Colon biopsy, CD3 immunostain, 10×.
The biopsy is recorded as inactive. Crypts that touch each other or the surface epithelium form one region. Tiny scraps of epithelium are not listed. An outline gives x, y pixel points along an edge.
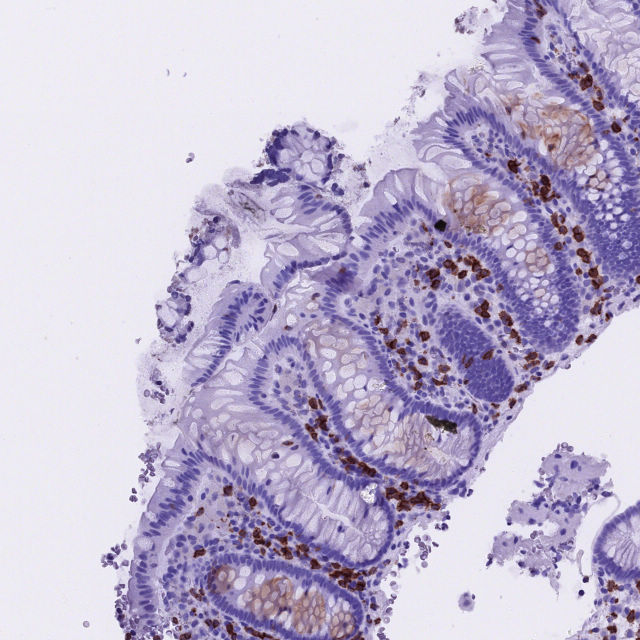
Epithelium makes up about 60% of the tissue, in 4 regions, 3 cut by the border.
Epithelium:
(637, 0) (505, 0) (502, 18) (482, 41) (485, 66) (451, 71) (441, 107) (411, 131) (417, 159) (438, 176) (419, 167) (390, 171) (374, 186) (358, 223) (324, 193) (341, 161) (335, 140) (303, 122) (274, 133) (265, 150) (269, 166) (228, 182) (219, 195) (222, 206) (196, 203) (202, 230) (169, 284) (171, 297) (156, 307) (166, 341) (175, 344) (191, 332) (186, 291) (207, 263) (241, 248) (241, 220) (266, 233) (267, 261) (258, 282) (225, 286) (184, 359) (179, 433) (132, 541) (127, 596) (144, 633) (162, 621) (157, 581) (166, 541) (213, 470) (259, 498) (318, 554) (355, 570) (388, 552) (396, 522) (381, 488) (336, 468) (302, 425) (272, 402) (267, 389) (284, 356) (302, 362) (337, 431) (366, 464) (442, 490) (479, 459) (479, 420) (413, 399) (376, 338) (339, 309) (340, 296) (361, 291) (412, 214) (487, 267) (536, 346) (556, 353) (572, 340) (582, 301) (566, 248) (520, 183) (472, 149) (467, 131) (481, 125) (496, 131) (554, 182) (604, 270) (619, 278) (639, 272) (639, 172) (605, 114) (543, 47) (543, 24) (552, 15) (639, 132)
(445, 305) (434, 325) (438, 342) (453, 358) (473, 396) (492, 403) (503, 401) (514, 385) (508, 365) (495, 353) (492, 341) (457, 306)
(639, 503) (607, 522) (593, 545) (598, 563) (620, 580) (639, 579)
(206, 566) (204, 586) (219, 609) (285, 639) (354, 639) (364, 622) (356, 596) (291, 563) (229, 552)